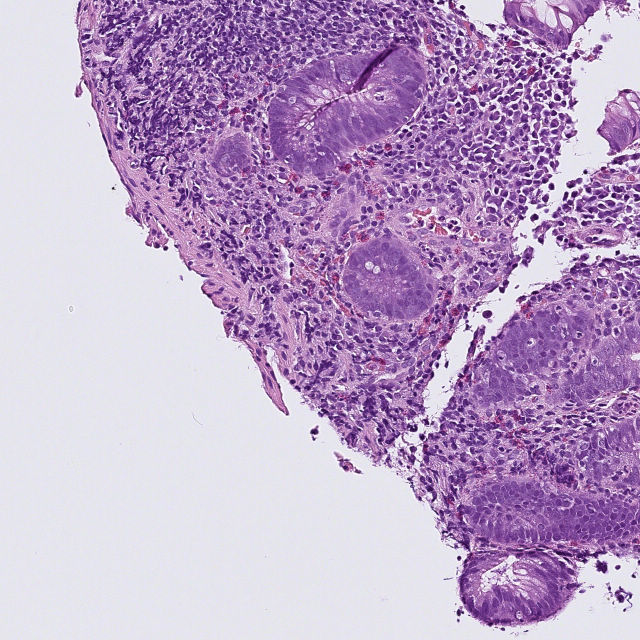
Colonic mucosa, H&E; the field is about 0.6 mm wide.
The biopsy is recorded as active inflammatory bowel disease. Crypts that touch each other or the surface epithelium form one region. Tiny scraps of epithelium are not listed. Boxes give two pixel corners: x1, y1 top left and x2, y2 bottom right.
Epithelium:
x1=268 y1=47 x2=426 y2=179
x1=502 y1=0 x2=602 y2=48
x1=598 y1=89 x2=639 y2=151
x1=212 y1=134 x2=250 y2=176
x1=343 y1=238 x2=435 y2=321
x1=475 y1=308 x2=593 y2=406
x1=563 y1=314 x2=639 y2=403
x1=458 y1=478 x2=639 y2=627
x1=587 y1=415 x2=639 y2=487
Epithelium makes up about 20% of the tissue, in 9 regions, 5 cut by the border.